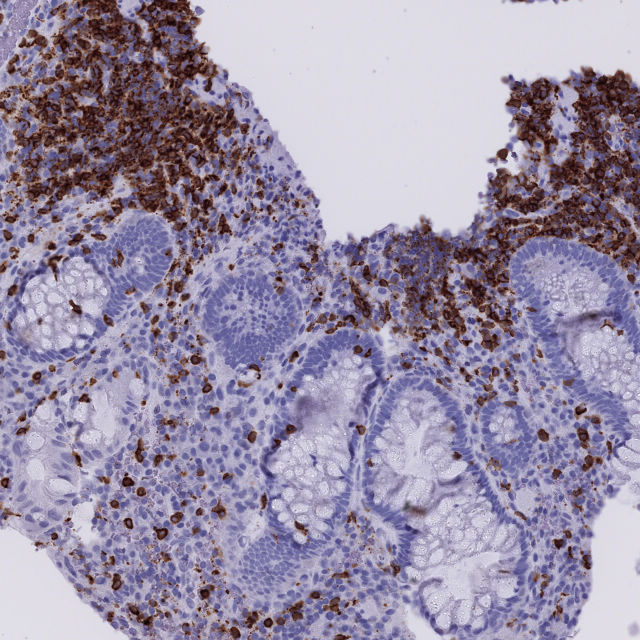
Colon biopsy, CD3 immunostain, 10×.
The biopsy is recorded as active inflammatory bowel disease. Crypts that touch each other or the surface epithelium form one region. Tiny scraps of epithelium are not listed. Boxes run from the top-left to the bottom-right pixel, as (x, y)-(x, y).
Epithelium:
(4, 215)-(175, 364)
(511, 238)-(639, 481)
(7, 355)-(154, 538)
(201, 270)-(301, 382)
(229, 328)-(532, 639)
(481, 397)-(536, 472)
Epithelium makes up about 35% of the tissue, in 6 regions, 2 cut by the border.